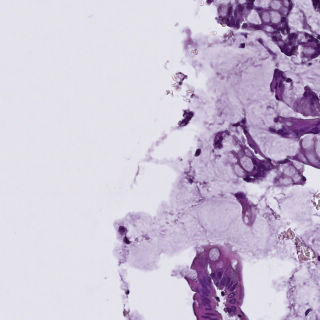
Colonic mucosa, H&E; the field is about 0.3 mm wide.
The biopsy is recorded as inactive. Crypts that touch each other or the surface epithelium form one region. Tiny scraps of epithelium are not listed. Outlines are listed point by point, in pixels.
Epithelium makes up about 35% of the tissue, in 4 regions, 3 cut by the border.
Epithelium:
207,0 217,7 217,20 232,37 256,36 258,46 273,60 300,61 307,66 319,61 319,31 305,17 299,28 293,24 297,0
314,90 306,87 302,97 292,106 294,115 278,114 267,129 271,134 297,144 296,152 283,159 273,159 261,149 249,132 245,120 234,124 230,130 215,134 213,144 218,149 223,147 226,137 230,138 229,165 237,176 251,184 270,178 274,186 280,189 304,186 307,182 304,174 306,166 319,170 319,95
205,245 196,253 185,277 193,294 196,319 224,319 222,309 235,319 248,319 242,308 246,292 240,257 223,246
239,191 233,195 233,199 240,207 240,219 242,223 252,230 257,222 261,210 259,205 252,201 246,193